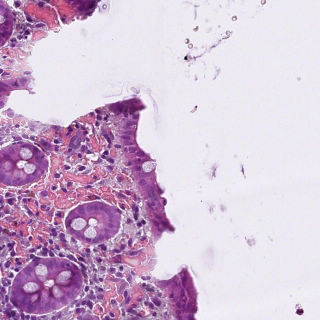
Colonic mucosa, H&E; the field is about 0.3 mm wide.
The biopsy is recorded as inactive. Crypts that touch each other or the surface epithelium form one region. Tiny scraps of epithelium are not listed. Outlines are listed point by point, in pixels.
Epithelium makes up about 30% of the tissue, in 8 regions, 5 cut by the border.
Epithelium:
27,75 19,74 12,78 0,81 0,106 4,104 7,96 12,91 23,90 28,86 30,79
0,0 0,48 11,36 15,22 9,6
57,0 68,13 80,18 91,15 99,3 98,0
119,101 107,108 108,117 115,128 120,153 143,199 151,230 158,236 172,226 165,211 164,191 157,180 156,161 137,141 140,112 144,108 137,98
44,152 29,142 15,143 2,150 0,184 19,188 40,180 49,165
102,202 80,205 68,215 66,229 73,238 93,246 106,242 118,232 121,224 118,212
68,260 37,258 16,277 11,300 15,306 43,314 71,302 82,288 83,277 79,268
166,280 163,288 175,319 197,319 195,315 198,311 198,294 191,277 182,272